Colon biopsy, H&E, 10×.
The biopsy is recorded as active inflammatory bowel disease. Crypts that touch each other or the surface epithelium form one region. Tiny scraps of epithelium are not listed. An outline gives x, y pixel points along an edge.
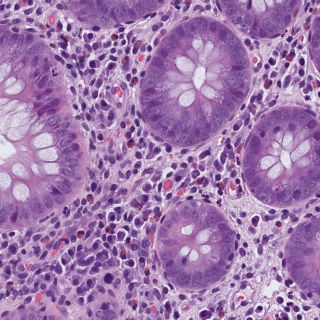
Epithelium makes up about 45% of the tissue, in 10 regions, 8 cut by the border.
Epithelium:
0,25 0,100 6,117 25,120 8,140 14,153 0,163 0,230 11,230 72,198 84,182 88,154 54,54 37,36
76,19 105,29 142,18 167,0 67,0
211,17 194,17 174,28 139,87 142,118 157,136 179,148 214,137 251,89 251,63 241,40
218,0 230,21 245,33 261,40 282,33 295,20 302,1
307,108 279,107 261,119 247,141 243,177 252,194 267,205 288,207 319,189 319,121
319,12 312,25 312,32 308,40 310,56 319,72
195,202 172,210 156,238 163,274 178,287 190,291 220,281 236,257 236,238 225,216 214,207
294,231 285,249 291,280 308,297 319,299 319,217
5,319 68,319 49,310 38,308 16,310
115,292 110,290 105,293 84,317 78,319 118,319 120,305